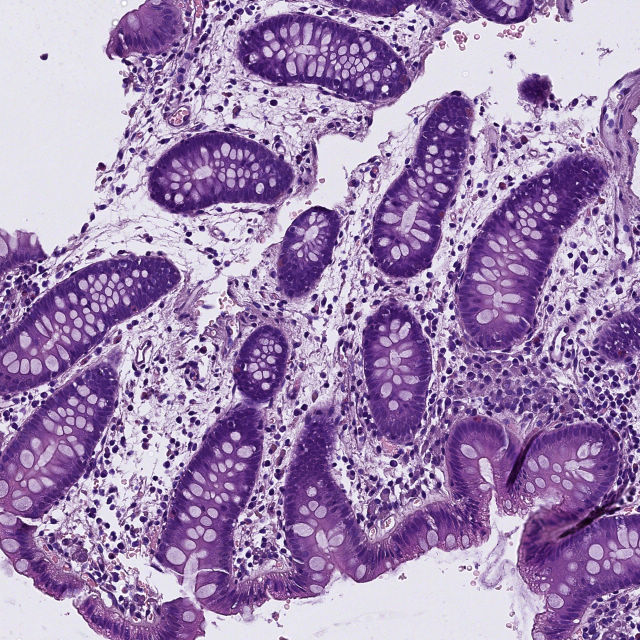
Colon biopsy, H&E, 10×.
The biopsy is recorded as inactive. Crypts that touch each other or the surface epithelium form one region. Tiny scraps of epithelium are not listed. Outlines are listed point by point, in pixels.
Epithelium makes up about 45% of the tissue, in 13 regions, 7 cut by the border.
Epithelium:
178,0 145,0 124,14 110,34 106,55 110,59 147,56 168,49 184,33
237,47 245,69 283,87 317,85 350,100 379,103 399,98 410,82 388,44 328,17 273,16 243,34
322,0 337,7 377,17 397,14 412,5 443,19 450,19 456,10 451,0
461,96 444,98 420,130 411,163 375,212 371,250 381,271 393,278 421,273 441,242 447,212 463,179 475,119 472,105
467,0 484,17 505,26 525,21 535,5 535,0
179,270 162,257 129,255 90,265 54,287 8,334 0,333 0,396 64,374 115,326 170,293
31,234 20,230 10,233 0,229 0,283 20,265 44,256 40,242
148,180 159,206 187,215 218,204 272,204 290,189 294,174 290,164 259,143 212,131 168,150
331,209 314,206 298,216 286,231 279,250 277,279 281,291 292,300 313,291 332,260 342,221
597,157 567,156 522,183 481,228 456,293 462,325 478,346 508,348 532,328 562,236 607,184
0,454 0,548 19,574 49,596 71,599 89,626 107,639 196,639 205,626 204,610 239,616 271,599 317,597 336,574 361,584 434,548 451,552 480,545 492,531 492,501 508,513 541,502 525,523 518,549 521,576 545,599 532,639 576,639 575,630 594,600 639,585 639,514 588,520 555,539 613,486 621,456 607,428 582,423 520,438 485,417 461,421 447,445 448,496 409,514 386,536 370,538 332,475 341,419 331,404 316,407 305,418 282,493 288,566 235,579 234,532 264,452 262,406 284,384 291,350 284,332 272,325 257,329 242,346 233,371 241,401 206,435 180,478 157,549 159,563 179,576 193,565 195,603 179,597 167,602 154,622 136,623 106,606 82,577 56,566 35,541 39,520 86,470 113,414 121,354 114,352 75,376 42,404
392,302 366,322 362,357 375,422 385,437 401,444 420,428 433,357 415,317
639,305 617,315 601,329 594,342 600,355 615,363 627,363 639,353